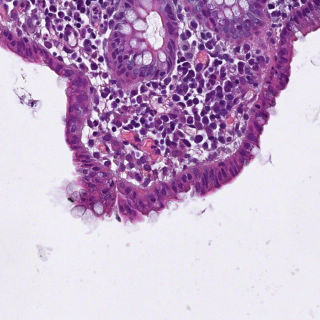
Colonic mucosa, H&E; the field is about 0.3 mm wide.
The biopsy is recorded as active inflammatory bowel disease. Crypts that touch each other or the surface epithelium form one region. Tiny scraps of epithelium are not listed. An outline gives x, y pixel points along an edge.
Epithelium makes up about 40% of the tissue, in 2 regions, 2 cut by the border.
Epithelium:
(319, 0) (309, 0) (288, 17) (238, 149) (224, 160) (189, 167) (150, 186) (115, 181) (112, 172) (85, 145) (85, 125) (92, 109) (91, 86) (84, 73) (65, 64) (33, 39) (15, 34) (0, 24) (0, 46) (29, 63) (46, 66) (65, 83) (66, 110) (62, 120) (65, 141) (75, 167) (75, 178) (68, 186) (68, 199) (74, 209) (101, 220) (113, 216) (120, 222) (134, 224) (160, 213) (172, 203) (216, 192) (234, 181) (258, 155) (264, 127) (276, 99) (290, 80) (291, 63) (296, 53) (294, 43) (319, 29)
(107, 64) (125, 85) (170, 73) (179, 47) (176, 1) (218, 36) (238, 44) (261, 33) (269, 0) (122, 0) (111, 24); excluding (152, 12) (159, 16) (162, 24) (159, 31) (162, 37) (162, 45) (159, 48) (155, 48) (147, 37) (148, 16)